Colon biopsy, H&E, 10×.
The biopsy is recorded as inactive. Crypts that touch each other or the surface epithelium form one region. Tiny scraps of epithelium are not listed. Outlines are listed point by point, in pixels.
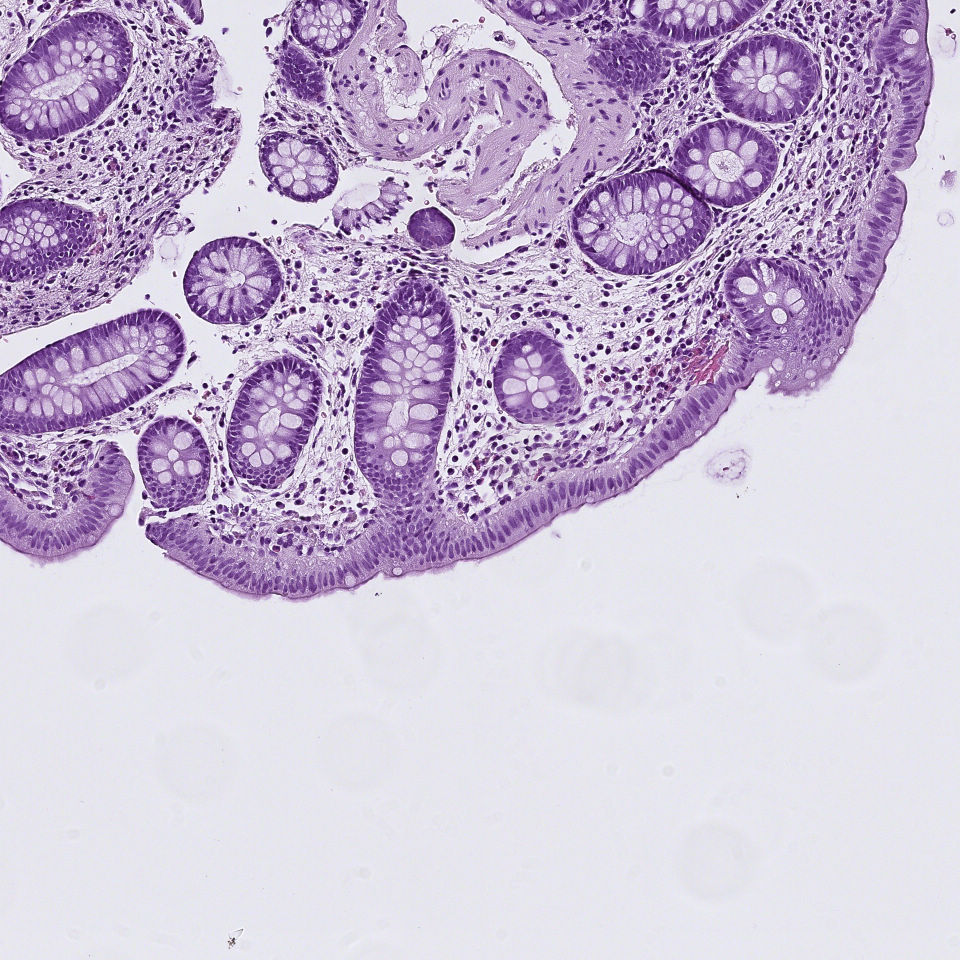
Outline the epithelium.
120,22 90,11 40,38 1,83 2,124 41,141 74,133 99,118 124,88 133,65 133,47
928,0 897,0 895,15 874,52 878,69 889,70 898,81 899,101 882,176 844,275 845,291 818,285 791,262 762,257 740,261 728,274 724,291 741,328 714,358 707,381 619,461 554,479 477,524 452,523 418,509 437,467 453,396 458,339 442,291 430,281 412,279 395,290 376,317 354,399 354,455 384,518 340,557 287,567 239,558 189,515 151,526 152,542 195,574 252,600 276,595 300,602 355,590 379,574 397,579 498,555 566,513 631,491 713,429 736,393 746,391 760,372 768,374 771,395 794,398 816,391 850,348 903,224 908,191 896,173 917,159 916,144 935,81
172,0 195,23 200,24 204,20 202,0
212,75 199,76 195,79 184,98 184,107 192,113 192,117 196,120 215,113 213,106 214,77
291,49 282,58 280,66 286,85 300,100 321,102 326,91 323,72 303,53
298,3 290,15 293,35 313,53 328,58 350,44 365,14 358,0 305,0
508,1 513,13 528,22 541,26 579,15 594,5 598,0
778,150 748,125 703,124 680,142 669,166 625,174 587,193 574,208 572,235 589,259 616,275 646,277 676,266 710,234 711,205 738,207 770,187; excluding 712,154 724,151 733,153 743,167 742,171 732,181 725,181 718,178 710,168 709,159
589,60 608,86 621,94 635,95 646,91 668,75 657,45 638,35 607,39 596,47
643,25 674,43 696,44 736,30 772,0 645,0
747,39 718,65 713,76 717,97 746,120 775,125 796,119 818,89 817,64 793,39 776,34
94,215 47,198 9,204 0,211 0,279 25,283 72,265 97,238
247,237 209,242 193,255 184,273 186,301 209,323 249,324 264,316 282,291 284,279 276,259
264,139 263,172 280,193 300,203 314,203 333,193 339,170 318,138 278,131
429,207 413,215 408,225 408,233 415,243 433,250 450,244 454,240 456,229 443,212
183,330 144,308 35,352 0,375 0,434 53,434 131,407 175,376; excluding 138,356 138,358 130,365 110,373 105,373 93,382 89,382 86,384 78,384 72,382 76,375 84,373 89,369 99,367 113,360 121,359 126,355
293,354 265,362 245,381 226,433 234,472 266,491 294,473 323,404 321,376
524,331 505,347 493,369 494,394 502,409 522,424 560,421 580,400 579,381 552,338 538,330
129,460 116,444 107,444 79,505 59,522 27,511 0,488 0,541 46,564 93,548 125,512 136,480
162,417 142,435 137,460 153,505 177,512 205,499 212,457 205,438 193,424 183,418
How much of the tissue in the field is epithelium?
About 40%.